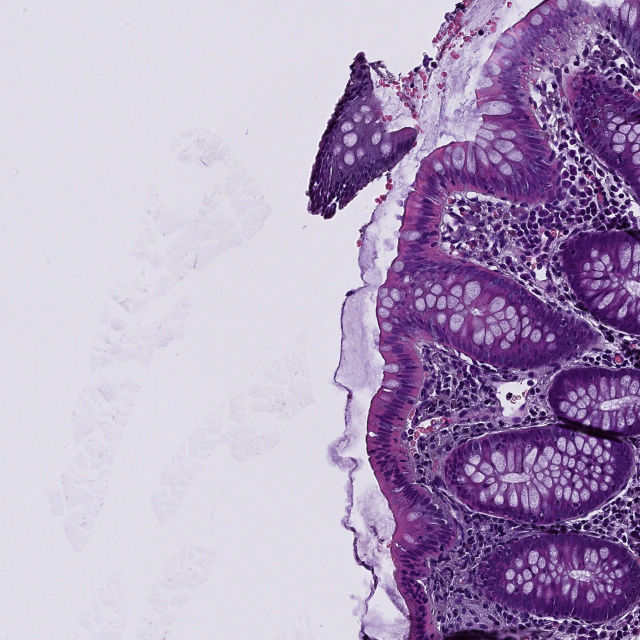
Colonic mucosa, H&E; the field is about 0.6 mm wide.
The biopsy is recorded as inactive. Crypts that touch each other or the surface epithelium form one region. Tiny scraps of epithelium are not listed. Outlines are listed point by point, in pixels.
Epithelium:
362,57 351,67 350,80 319,144 309,180 308,209 326,219 417,145 420,135 414,127 389,129
639,0 545,0 507,29 480,72 475,95 481,123 474,139 425,158 406,199 396,256 376,297 383,378 365,441 395,522 390,551 407,639 488,639 475,629 441,632 431,617 430,562 453,545 458,526 416,481 404,447 423,377 418,344 532,370 586,351 597,337 587,323 552,310 509,277 449,256 441,246 445,209 463,193 532,204 555,198 555,158 532,110 534,73 571,53 589,27 613,35 639,66
583,70 567,82 573,121 587,146 623,177 639,204 639,100
578,235 562,251 574,293 597,320 639,335 639,232
639,367 564,371 548,394 561,424 461,445 444,465 449,489 478,511 536,525 596,510 634,467 627,440 639,435
477,571 477,586 488,599 558,619 605,622 639,599 634,556 621,545 572,532 515,540
Epithelium makes up about 55% of the tissue, in 6 regions, 5 cut by the border.